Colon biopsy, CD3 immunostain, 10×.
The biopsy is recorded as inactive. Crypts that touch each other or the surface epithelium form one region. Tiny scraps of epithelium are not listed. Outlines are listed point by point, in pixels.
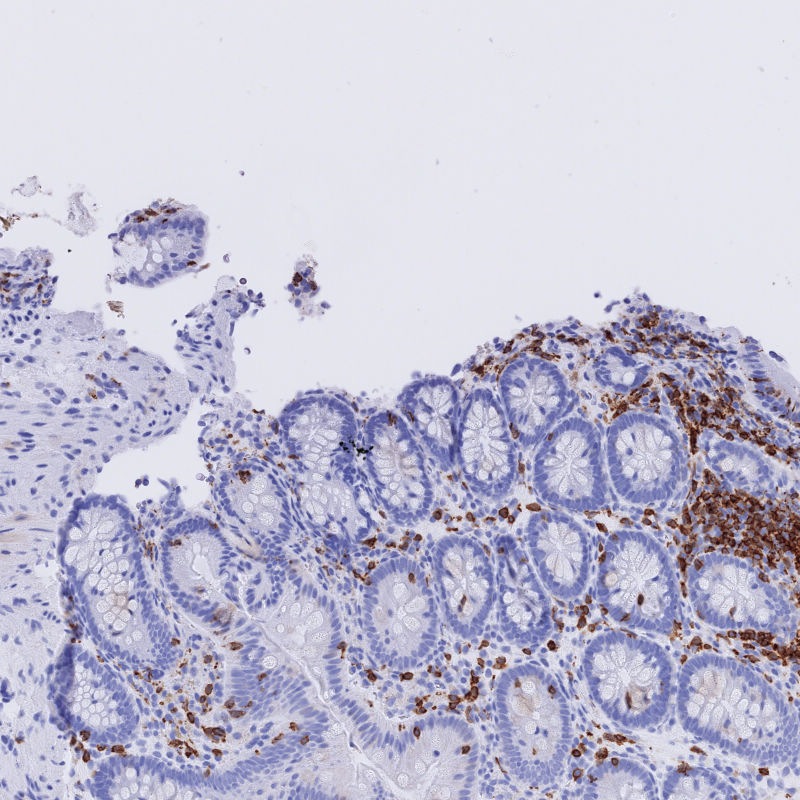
Epithelium:
(207, 219) (197, 211) (173, 210) (152, 221) (130, 222) (112, 237) (111, 249) (124, 261) (113, 271) (113, 280) (120, 285) (153, 289) (184, 275) (197, 274) (209, 238)
(399, 397) (403, 414) (435, 458) (456, 467) (478, 496) (491, 501) (513, 490) (520, 449) (534, 460) (533, 479) (543, 499) (576, 513) (604, 504) (606, 462) (617, 491) (631, 503) (666, 500) (687, 476) (679, 436) (659, 417) (625, 413) (609, 427) (605, 449) (595, 425) (582, 417) (556, 426) (568, 405) (568, 383) (544, 357) (513, 359) (499, 381) (499, 397) (488, 389) (463, 391) (444, 377) (412, 382)
(593, 362) (593, 376) (597, 383) (621, 394) (644, 384) (648, 369) (638, 359) (619, 347) (609, 347) (602, 351)
(746, 336) (739, 360) (750, 394) (760, 408) (799, 430) (799, 385) (758, 339)
(91, 495) (74, 505) (58, 531) (58, 560) (95, 642) (159, 678) (178, 664) (182, 646) (151, 599) (138, 524) (115, 496)
(344, 402) (299, 396) (281, 411) (293, 466) (288, 487) (255, 459) (220, 474) (219, 503) (241, 529) (241, 545) (202, 513) (160, 537) (160, 575) (175, 606) (223, 642) (228, 713) (268, 723) (269, 741) (221, 768) (116, 754) (91, 775) (95, 799) (404, 799) (381, 773) (419, 799) (477, 799) (474, 727) (443, 713) (396, 725) (349, 675) (338, 601) (292, 548) (300, 523) (334, 554) (361, 546) (376, 527) (363, 501) (357, 417)
(589, 533) (565, 513) (542, 509) (527, 520) (527, 553) (514, 537) (503, 536) (494, 563) (482, 543) (451, 534) (434, 549) (431, 576) (407, 556) (385, 562) (362, 588) (361, 630) (370, 656) (383, 670) (413, 671) (436, 647) (443, 620) (453, 634) (473, 640) (494, 611) (507, 641) (518, 648) (540, 646) (554, 629) (551, 597) (570, 601) (588, 587)
(385, 410) (366, 426) (365, 467) (388, 514) (398, 523) (416, 525) (428, 516) (434, 484) (415, 435) (400, 416)
(708, 450) (706, 460) (712, 471) (735, 488) (757, 496) (775, 489) (776, 467) (756, 449) (723, 439)
(601, 634) (581, 659) (581, 672) (591, 697) (610, 720) (622, 726) (645, 729) (656, 725) (668, 713) (673, 695) (674, 666) (654, 641) (624, 629)
(615, 531) (599, 560) (596, 592) (600, 606) (617, 622) (660, 634) (672, 632) (679, 623) (681, 599) (667, 551) (648, 534)
(687, 571) (693, 611) (714, 629) (779, 634) (797, 621) (795, 604) (764, 571) (737, 555) (707, 553)
(69, 642) (57, 663) (56, 713) (66, 727) (94, 745) (129, 740) (139, 725) (133, 698) (112, 669) (81, 644)
(516, 665) (495, 687) (500, 760) (514, 781) (541, 787) (565, 767) (574, 738) (571, 705) (554, 676) (533, 664)
(581, 787) (582, 799) (739, 799) (732, 786) (713, 772) (681, 765) (667, 776) (659, 799) (647, 770) (636, 761) (616, 757) (597, 763)
(687, 661) (677, 697) (686, 730) (751, 763) (799, 763) (799, 718) (765, 678) (727, 656) (705, 653)
Epithelium makes up about 50% of the tissue, in 16 regions, 4 cut by the border.